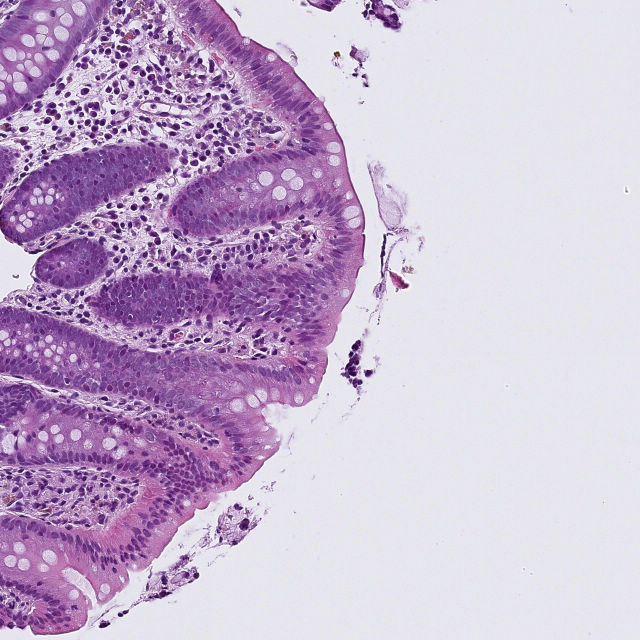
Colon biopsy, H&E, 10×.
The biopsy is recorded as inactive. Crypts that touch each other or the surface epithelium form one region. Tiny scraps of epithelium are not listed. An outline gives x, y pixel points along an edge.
Epithelium makes up about 60% of the tissue, in 6 regions, 5 cut by the border.
Epithelium:
216,0 168,0 185,34 218,52 253,102 289,127 289,137 276,149 195,179 178,193 170,216 187,235 206,239 306,215 320,226 321,245 296,265 130,275 104,286 90,305 128,329 201,317 277,321 287,330 286,353 247,362 214,352 150,352 47,315 0,307 0,374 171,408 221,441 218,450 202,449 126,417 62,403 29,385 1,384 0,465 102,468 138,479 143,489 105,531 0,515 0,591 25,596 33,607 15,612 0,602 0,630 28,627 42,636 78,630 92,604 67,571 82,575 106,603 129,583 130,572 144,570 196,510 249,481 279,448 266,420 268,405 301,407 313,399 328,365 327,347 355,291 366,218 335,122 293,67 243,35
113,0 23,0 0,28 0,121 50,87
362,14 367,20 378,20 384,28 395,32 402,27 400,15 394,6 385,3 383,0 369,0
4,146 0,146 0,191 13,173 15,165 14,153
174,158 156,144 109,145 67,154 34,171 0,211 2,232 18,244 36,240 165,176
107,249 99,242 78,238 48,251 37,261 35,271 51,286 66,290 84,287 103,274 110,258